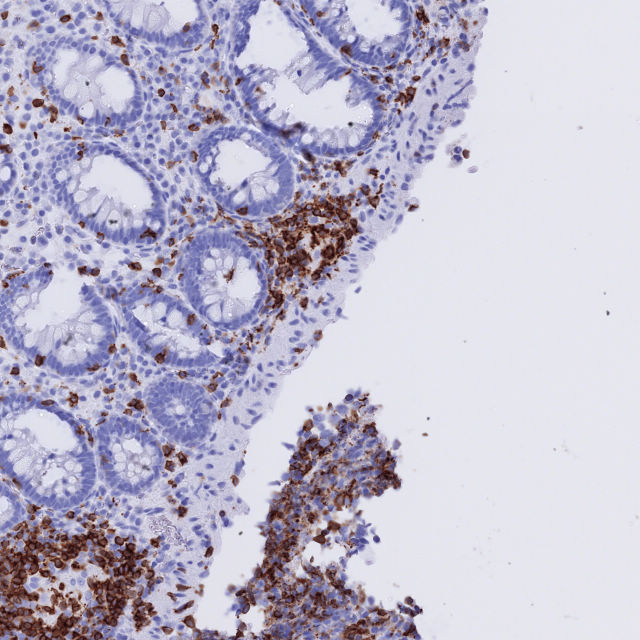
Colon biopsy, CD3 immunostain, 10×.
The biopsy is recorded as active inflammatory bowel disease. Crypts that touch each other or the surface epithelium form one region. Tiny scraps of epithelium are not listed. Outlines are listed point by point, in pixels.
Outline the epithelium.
28,49 31,85 63,115 86,127 125,129 142,117 145,99 139,77 105,45 57,34; excluding 98,78 110,68 126,73 129,83 134,88 132,95 120,102 108,101 106,99 105,89 102,83 98,81
95,0 116,28 135,40 155,47 190,50 204,40 210,26 203,0 191,0 195,18 179,27 171,25 171,14 162,4 143,5 140,0
246,0 230,27 230,65 244,105 260,129 220,126 203,135 195,147 194,172 204,192 227,212 265,218 280,212 296,190 295,169 281,142 306,158 340,159 358,155 378,139 387,118 388,103 367,76 344,64 305,26 288,17 287,25 302,34 305,48 283,71 284,75 306,95 330,81 347,78 344,102 349,108 366,105 371,115 363,122 351,120 344,127 336,125 324,130 302,120 292,122 287,111 272,118 277,104 268,103 263,85 274,90 280,72 257,63 240,66 237,62 251,40 251,19 267,0; excluding 267,160 261,170 251,173 237,183 228,184 216,174 220,170 218,158 222,152 221,147 225,142 241,142 257,151
297,0 312,26 343,57 375,68 411,66 414,17 409,0 376,0 399,24 396,33 369,39 357,30 346,0
0,130 0,199 9,195 17,184 19,179 19,169 15,158 15,151 7,141 4,133
52,151 51,199 74,224 123,247 151,247 168,229 163,192 123,150 104,142 71,142; excluding 82,179 91,172 96,158 111,157 141,179 149,193 149,205 136,211 107,195 96,203 99,189 94,186 82,187
229,232 204,230 184,247 179,280 186,302 149,283 120,290 118,308 131,342 158,364 212,367 219,357 210,349 215,344 210,328 239,331 266,310 271,287 266,268 249,244; excluding 245,269 254,273 257,284 260,288 251,300 245,298 233,298 230,296 229,286 235,283 239,275
12,276 0,291 0,336 7,345 35,365 65,379 82,378 101,369 115,351 117,328 111,309 96,289 84,283 78,292 80,306 74,315 60,324 34,331 26,322 18,321 39,305 40,295 54,279 54,269 46,264
153,382 145,399 152,421 169,440 196,448 213,430 217,418 214,402 201,386 171,377
0,481 1,536 13,531 21,523 25,515 25,508 20,497 9,486
0,395 0,471 40,507 79,507 100,470 109,487 128,497 151,491 165,471 161,442 136,421 107,420 95,433 93,451 80,422 53,400 17,390; excluding 14,423 31,410 43,411 67,426 75,443 72,448 63,452 55,448 48,449 39,443 37,436 28,427 16,427
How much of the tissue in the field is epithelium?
About 35%.